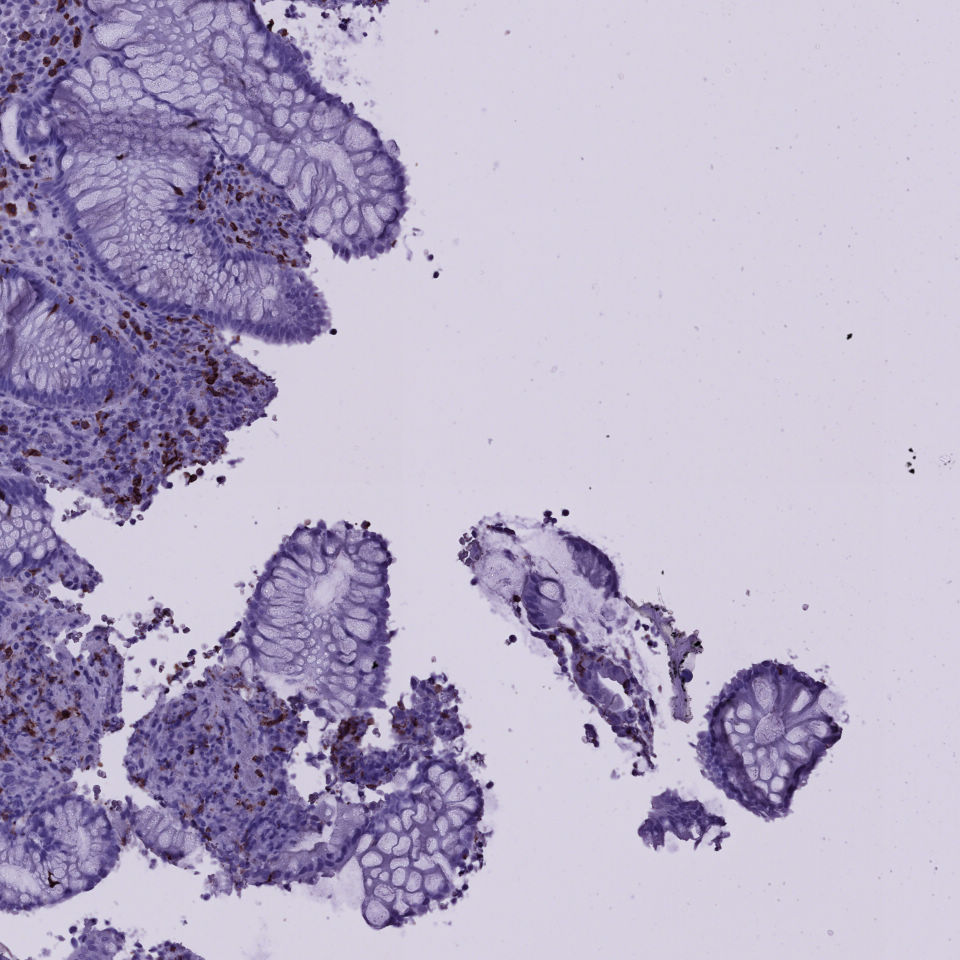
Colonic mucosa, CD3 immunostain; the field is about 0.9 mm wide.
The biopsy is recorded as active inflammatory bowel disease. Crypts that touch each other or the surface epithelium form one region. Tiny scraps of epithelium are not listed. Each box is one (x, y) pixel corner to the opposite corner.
Epithelium:
(0, 0) to (409, 347)
(0, 263) to (140, 411)
(0, 474) to (74, 578)
(220, 522) to (394, 723)
(520, 569) to (569, 631)
(554, 532) to (620, 601)
(248, 756) to (486, 931)
(571, 652) to (641, 738)
(695, 660) to (842, 820)
(0, 792) to (122, 912)
(128, 805) to (197, 865)
(637, 790) to (726, 850)
(69, 929) to (119, 959)
Epithelium makes up about 50% of the tissue, in 13 regions, 5 cut by the border.